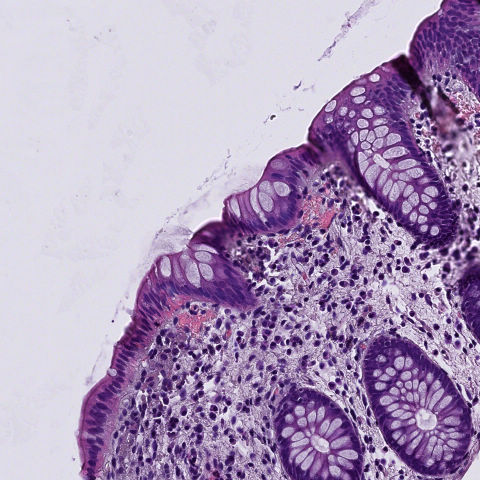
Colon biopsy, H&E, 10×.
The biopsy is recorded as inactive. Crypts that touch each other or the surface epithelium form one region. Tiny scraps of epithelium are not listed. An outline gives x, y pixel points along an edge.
Epithelium makes up about 45% of the tissue, in 4 regions, 3 cut by the border.
Epithelium:
479,0 444,0 418,27 407,53 350,83 317,114 304,144 276,155 256,184 224,201 219,220 202,227 183,250 154,262 105,376 83,403 77,431 83,479 102,476 121,402 158,330 184,301 239,311 251,307 254,290 233,262 233,247 294,225 305,188 328,166 340,163 419,243 437,249 455,240 460,210 418,147 410,114 426,81 445,71 457,73 479,101
383,335 370,344 363,363 377,425 408,467 429,477 447,476 467,457 474,433 471,412 447,373 418,346
472,266 457,282 463,317 479,343 479,266
293,389 274,420 279,458 292,479 361,479 364,450 342,409 317,390